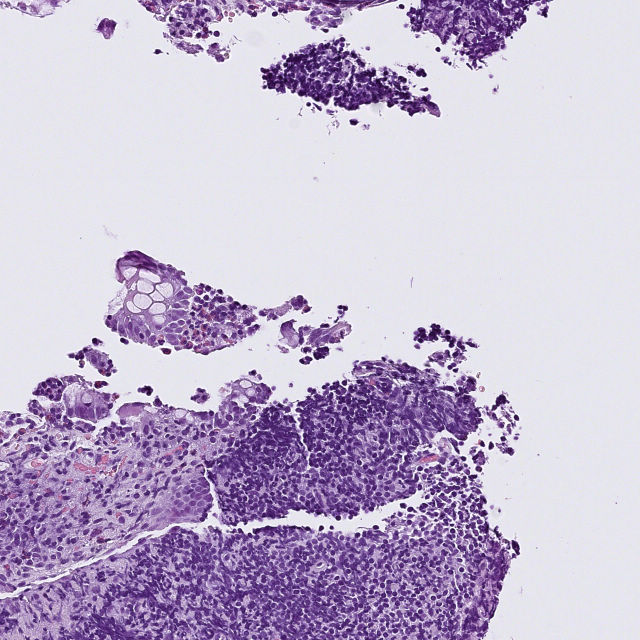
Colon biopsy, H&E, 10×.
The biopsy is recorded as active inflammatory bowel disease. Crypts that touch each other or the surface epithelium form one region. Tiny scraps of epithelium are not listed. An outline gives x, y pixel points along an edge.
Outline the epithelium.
131,251 117,262 115,271 132,290 105,323 126,339 153,347 168,343 178,350 187,339 191,288 181,271
59,401 68,419 99,420 109,414 113,407 109,393 90,388 85,383 65,390
87,351 85,354 86,360 101,375 109,377 116,372 113,361 108,354 94,348 91,348
269,388 264,383 239,378 229,385 231,392 216,411 200,411 196,415 205,427 224,429 231,423 244,422 269,398
311,308 308,305 307,300 302,295 299,294 292,297 279,307 264,308 257,312 260,316 266,317 269,320 270,319 275,320 279,316 283,315 289,309 301,310 303,313 306,313
280,331 283,341 294,348 302,344 312,347 339,343 350,333 352,327 348,322 341,321 334,322 332,325 326,322 320,327 302,325 295,328 294,323 288,321 284,323
201,474 194,472 180,476 174,482 162,502 168,521 195,524 208,517 214,499 208,481
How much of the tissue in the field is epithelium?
About 10%.